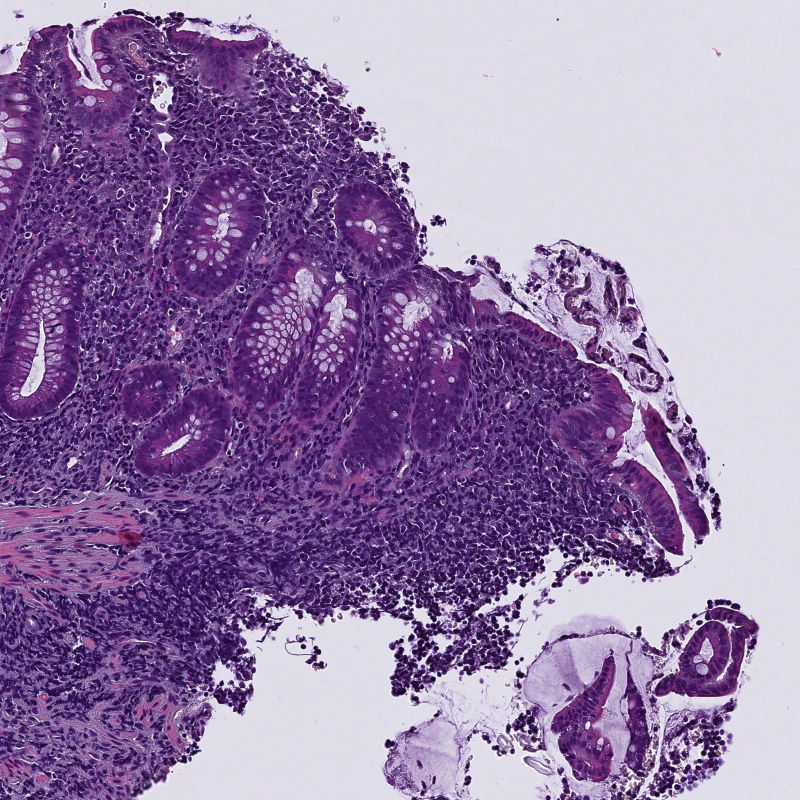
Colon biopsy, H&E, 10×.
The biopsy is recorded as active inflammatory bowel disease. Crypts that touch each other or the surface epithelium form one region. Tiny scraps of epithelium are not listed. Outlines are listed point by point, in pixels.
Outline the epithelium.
(142, 19) (114, 18) (93, 33) (94, 71) (76, 65) (65, 31) (51, 26) (32, 34) (14, 72) (0, 73) (0, 269) (42, 137) (43, 108) (36, 93) (40, 66) (49, 63) (57, 71) (77, 123) (94, 131) (110, 129) (127, 117) (135, 103) (134, 87) (122, 57) (133, 41) (149, 31) (149, 24)
(166, 30) (168, 42) (197, 61) (203, 82) (221, 90) (233, 87) (243, 78) (252, 60) (268, 42) (264, 36) (245, 41) (221, 40) (176, 26)
(68, 239) (46, 249) (27, 269) (10, 309) (0, 357) (0, 405) (19, 420) (51, 412) (78, 378) (86, 257)
(244, 166) (211, 174) (174, 235) (175, 273) (187, 291) (202, 298) (221, 294) (240, 277) (264, 219) (262, 190)
(302, 238) (283, 254) (242, 320) (232, 378) (247, 410) (257, 415) (276, 405) (297, 379) (296, 413) (312, 421) (350, 382) (365, 306) (357, 282) (339, 280) (326, 251)
(371, 183) (344, 188) (335, 209) (339, 233) (357, 264) (376, 277) (394, 275) (378, 294) (377, 347) (366, 392) (332, 463) (337, 481) (344, 485) (398, 459) (409, 417) (421, 448) (434, 449) (447, 437) (470, 388) (470, 329) (507, 326) (547, 349) (563, 349) (568, 359) (578, 357) (566, 339) (489, 299) (474, 297) (472, 289) (480, 282) (481, 271) (467, 275) (429, 264) (407, 268) (415, 233) (395, 203)
(168, 367) (152, 364) (133, 372) (122, 393) (122, 406) (127, 416) (143, 421) (153, 417) (169, 402) (178, 381)
(584, 362) (582, 379) (591, 390) (592, 401) (587, 408) (564, 415) (558, 421) (555, 433) (565, 447) (598, 476) (628, 490) (642, 505) (658, 542) (667, 552) (680, 555) (685, 538) (680, 517) (684, 516) (699, 539) (706, 535) (709, 524) (694, 494) (689, 472) (670, 440) (668, 428) (655, 409) (640, 409) (645, 437) (676, 493) (675, 498) (646, 467) (621, 454) (625, 433) (631, 427) (636, 408) (630, 393) (608, 370) (593, 362)
(227, 399) (215, 389) (190, 393) (146, 431) (135, 450) (137, 468) (154, 478) (176, 478) (208, 465) (229, 436)
(755, 621) (728, 608) (709, 610) (704, 616) (707, 622) (685, 647) (677, 672) (657, 685) (657, 696) (673, 693) (692, 698) (716, 698) (733, 692) (738, 683) (746, 640) (758, 630)
(612, 656) (604, 660) (597, 680) (557, 714) (551, 725) (572, 774) (582, 782) (605, 783) (614, 766) (614, 749) (600, 727) (617, 676)
(630, 676) (627, 678) (625, 692) (622, 696) (623, 700) (627, 702) (629, 717) (625, 722) (625, 728) (629, 732) (629, 741) (623, 762) (637, 774) (645, 769) (646, 752) (652, 740) (645, 704)
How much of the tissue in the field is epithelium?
About 25%.